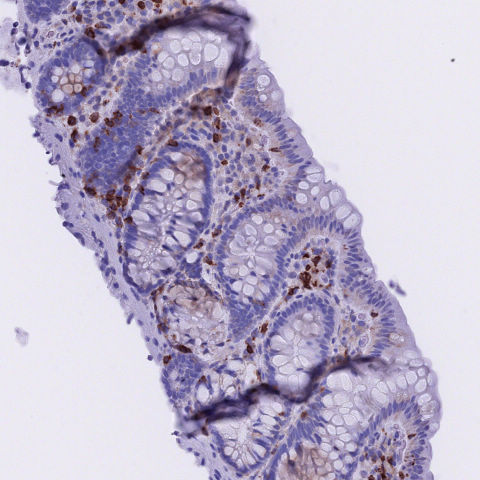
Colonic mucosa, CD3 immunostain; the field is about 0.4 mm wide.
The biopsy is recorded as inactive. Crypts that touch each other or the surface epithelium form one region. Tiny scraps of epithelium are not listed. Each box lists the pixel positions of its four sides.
Epithelium:
left=23, top=0, right=70, bottom=27
left=36, top=35, right=108, bottom=116
left=81, top=0, right=442, bottom=479
Epithelium makes up about 65% of the tissue, in 3 regions, 2 cut by the border.